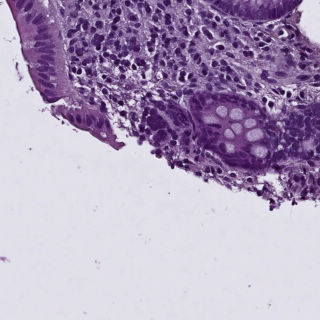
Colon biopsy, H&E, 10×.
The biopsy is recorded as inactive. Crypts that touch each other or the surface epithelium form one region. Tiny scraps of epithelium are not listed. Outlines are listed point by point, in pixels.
Epithelium:
6,0 16,24 29,78 53,112 59,113 77,129 115,150 122,148 124,144 118,141 109,119 91,109 88,101 76,95 68,82 63,40 55,11 43,0
189,100 194,137 231,168 262,174 285,163 319,161 319,102 271,115 230,92 204,91
205,0 226,15 250,22 278,19 296,9 303,0
Epithelium makes up about 30% of the tissue, in 3 regions, 3 cut by the border.